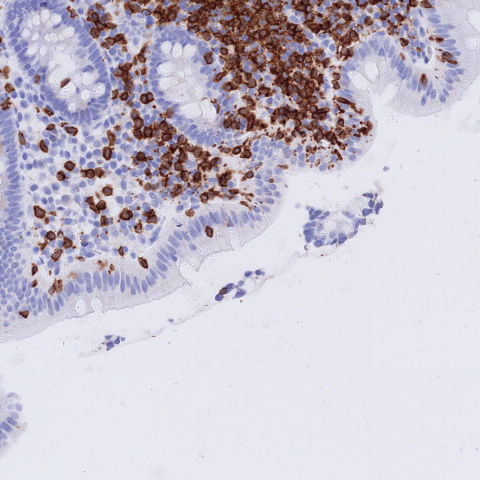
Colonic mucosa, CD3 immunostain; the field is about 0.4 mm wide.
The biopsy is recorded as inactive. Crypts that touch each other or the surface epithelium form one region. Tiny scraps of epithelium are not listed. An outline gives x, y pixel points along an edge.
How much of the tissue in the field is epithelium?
About 45%.
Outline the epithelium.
(479, 0) (420, 0) (434, 45) (433, 74) (417, 67) (383, 36) (373, 36) (350, 48) (333, 76) (335, 141) (317, 147) (290, 139) (258, 137) (249, 152) (254, 170) (250, 189) (241, 201) (218, 205) (176, 222) (152, 254) (138, 264) (99, 261) (73, 269) (50, 283) (38, 276) (30, 257) (18, 125) (13, 101) (0, 81) (0, 342) (93, 313) (92, 299) (99, 300) (104, 313) (160, 299) (188, 285) (179, 269) (182, 262) (198, 270) (208, 256) (233, 250) (233, 237) (239, 239) (241, 247) (268, 227) (282, 205) (283, 192) (288, 188) (284, 175) (288, 171) (331, 173) (356, 162) (371, 146) (377, 121) (369, 91) (357, 88) (352, 75) (359, 73) (377, 92) (393, 83) (396, 92) (390, 102) (399, 112) (423, 116) (449, 108) (479, 74) (479, 43) (475, 48) (467, 45) (470, 37) (479, 37) (468, 14) (479, 11)
(12, 0) (3, 29) (19, 68) (50, 110) (79, 128) (93, 126) (109, 109) (113, 81) (92, 29) (65, 0); excluding (69, 55) (75, 63) (76, 68) (60, 82) (52, 83) (50, 81) (50, 76) (54, 69) (50, 66) (50, 62) (54, 59) (54, 55) (57, 52)
(163, 25) (149, 48) (147, 69) (158, 105) (195, 144) (220, 148) (231, 143) (247, 126) (233, 87) (203, 42); excluding (162, 65) (186, 63) (194, 71) (194, 78) (203, 89) (203, 100) (207, 101) (215, 111) (212, 119) (202, 115) (191, 117) (182, 110) (185, 103) (172, 96) (169, 86) (163, 88) (160, 84) (163, 78) (171, 76) (169, 73) (165, 74) (160, 71)
(379, 182) (374, 182) (375, 190) (362, 192) (344, 208) (331, 211) (307, 205) (307, 221) (302, 226) (305, 242) (315, 248) (332, 246) (336, 249) (356, 236) (361, 226) (373, 225) (369, 216) (378, 215) (384, 206) (379, 197) (383, 191)
(0, 389) (1, 451) (8, 447) (9, 441) (15, 437) (15, 432) (23, 429) (23, 424) (20, 421) (22, 405) (15, 399) (15, 392) (4, 393)